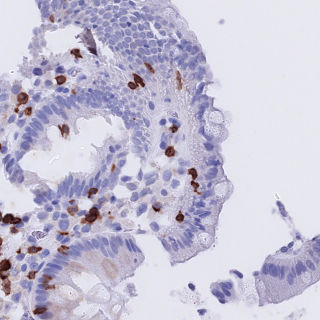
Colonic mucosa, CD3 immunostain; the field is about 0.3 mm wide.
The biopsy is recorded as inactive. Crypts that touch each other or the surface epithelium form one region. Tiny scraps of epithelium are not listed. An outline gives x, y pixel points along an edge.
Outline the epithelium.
1,74 0,117 4,117 13,113 24,100 23,86 20,82 10,81 5,74
34,0 46,21 94,32 114,56 96,55 86,82 31,115 15,150 1,158 9,182 28,187 39,207 104,197 124,180 130,153 148,160 147,120 171,105 185,113 192,158 173,223 158,240 173,265 211,249 234,190 223,175 228,117 207,94 213,73 171,0; excluding 122,121 120,137 108,136 95,148 96,152 91,154 94,167 90,172 70,172 51,186 37,173 23,169 20,164 28,152 46,151 50,148 51,140 47,132 51,126 57,129 61,137 69,138 77,128 79,118 101,116 110,124 109,116 112,115
134,235 98,234 61,246 35,285 35,317 121,319 136,289 128,285 120,293 115,288 133,277 145,260
319,235 293,257 272,258 254,272 254,290 260,306 289,300 319,281
228,278 218,280 212,283 209,287 211,295 221,305 237,303 240,298 235,283
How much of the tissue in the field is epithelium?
About 60%.